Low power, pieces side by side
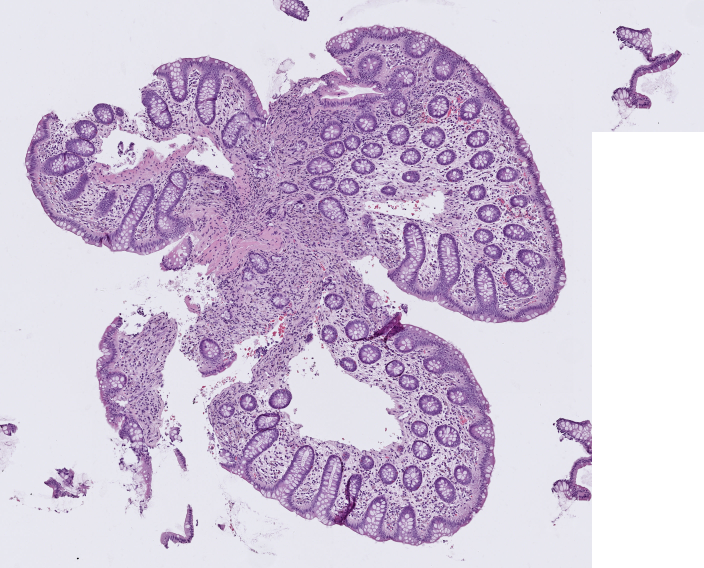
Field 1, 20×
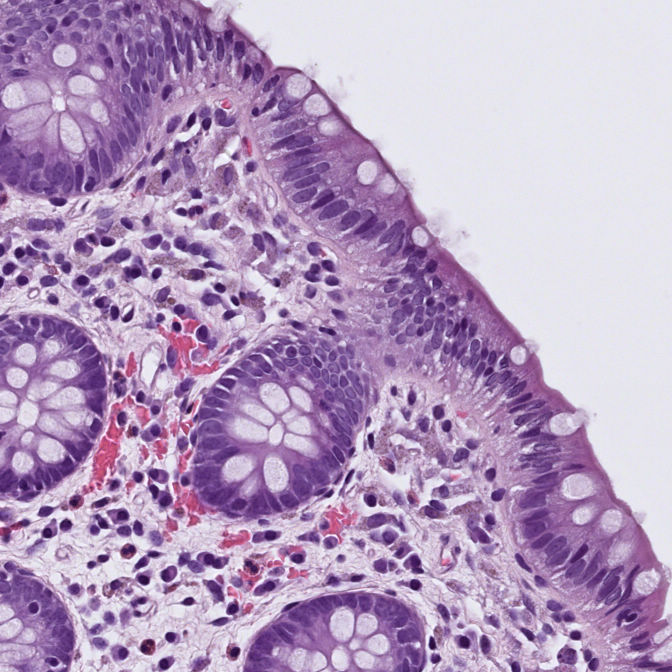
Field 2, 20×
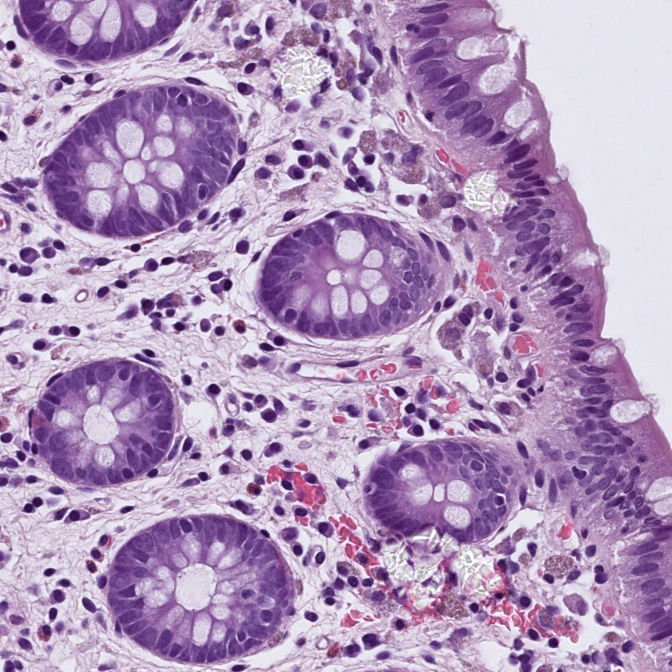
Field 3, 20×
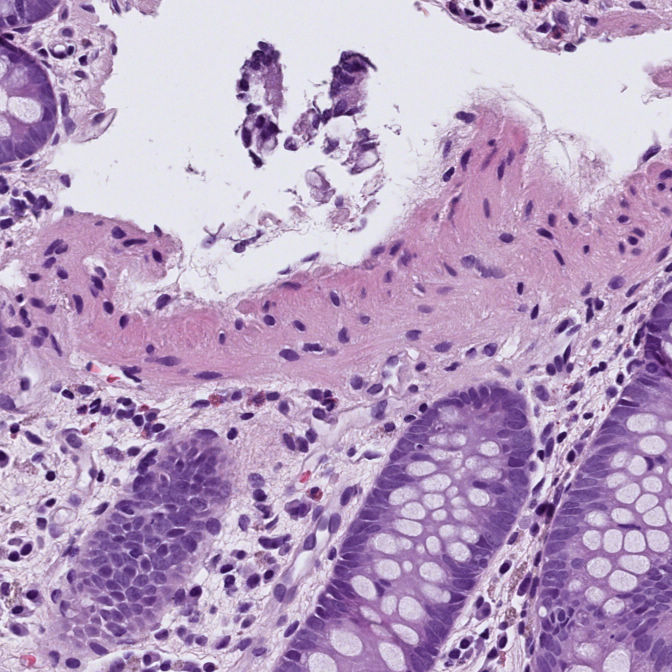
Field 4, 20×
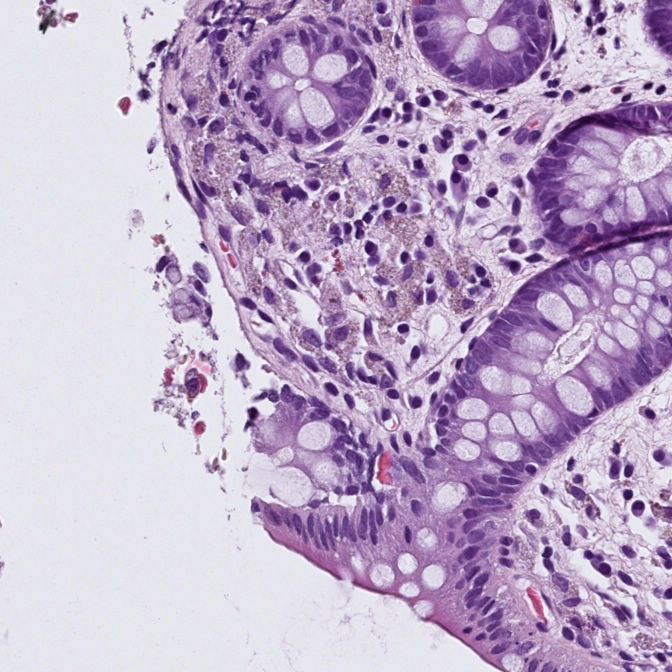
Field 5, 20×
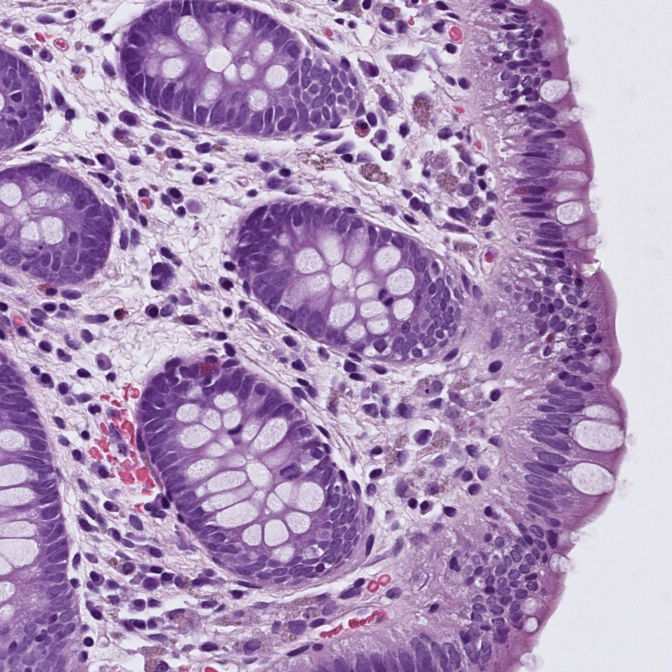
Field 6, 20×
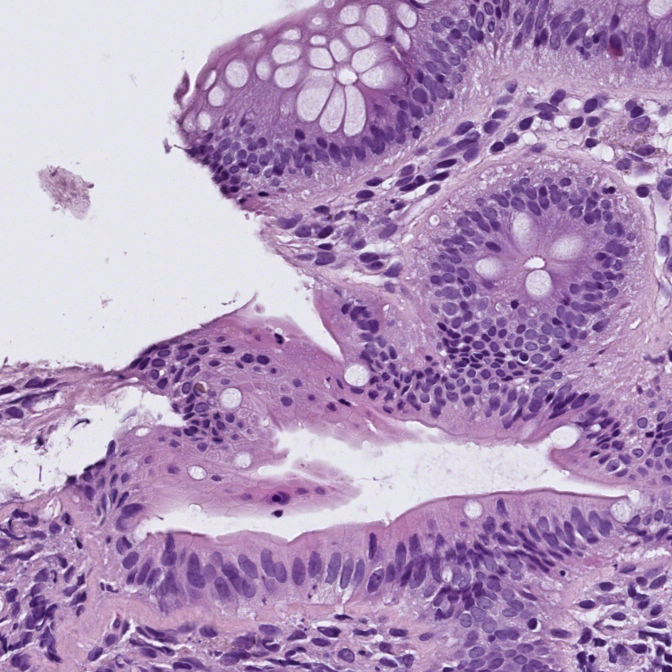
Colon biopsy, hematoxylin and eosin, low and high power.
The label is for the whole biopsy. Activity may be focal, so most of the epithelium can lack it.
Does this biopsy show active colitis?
Inactive: the epithelium is free of neutrophils.